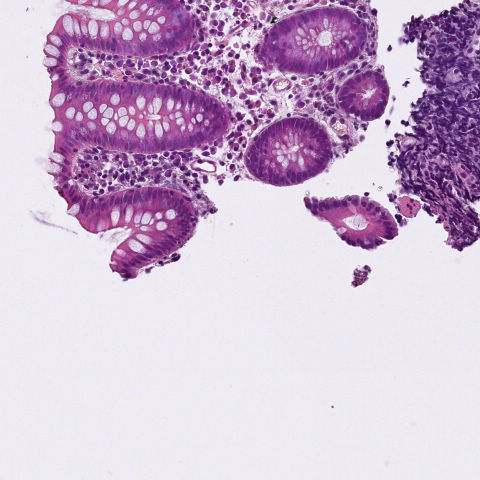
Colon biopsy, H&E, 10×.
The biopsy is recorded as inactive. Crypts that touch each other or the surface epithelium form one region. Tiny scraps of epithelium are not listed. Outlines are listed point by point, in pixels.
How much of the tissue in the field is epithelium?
About 45%.
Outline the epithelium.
64,0 74,9 56,22 43,50 57,126 50,174 82,228 95,234 118,228 129,232 112,254 112,270 129,280 190,238 197,223 193,207 164,187 89,196 74,182 76,155 85,147 148,154 195,148 224,135 230,117 217,99 198,90 85,81 70,73 73,49 138,58 183,49 196,22 175,0
315,120 289,117 266,128 246,153 250,172 274,186 297,185 320,174 328,166 333,148 327,131
368,30 362,20 340,7 300,11 267,34 256,56 286,72 318,75 356,59 367,44
376,71 357,74 343,85 338,95 338,104 345,113 367,122 384,113 390,88 383,75
307,203 314,216 329,223 341,239 354,247 373,250 392,240 398,231 391,214 379,203 363,196 348,195 323,200 313,198